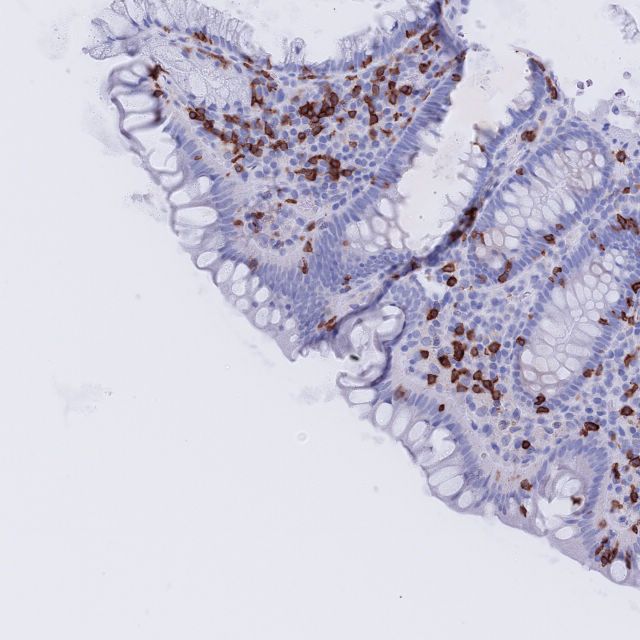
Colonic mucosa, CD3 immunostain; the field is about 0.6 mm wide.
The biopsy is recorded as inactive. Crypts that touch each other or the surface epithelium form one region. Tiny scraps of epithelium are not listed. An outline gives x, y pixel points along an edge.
Epithelium:
118,1 112,10 126,25 115,39 120,54 131,60 109,73 105,92 128,150 165,194 168,224 193,265 207,271 222,296 256,330 271,335 288,359 315,351 359,363 366,352 377,353 377,361 354,375 344,373 335,387 348,406 364,408 362,420 401,445 432,497 458,514 493,516 545,538 583,568 639,590 639,526 624,537 604,515 613,457 602,440 570,436 528,473 505,473 484,458 453,403 395,375 395,351 421,321 430,297 415,278 419,260 399,222 407,198 398,184 421,154 438,153 425,138 441,137 470,49 406,126 369,186 286,258 253,244 242,184 207,150 156,81 164,73 188,101 253,113 266,100 258,78 226,56 151,29 205,41 269,70 326,75 355,72 391,56 426,30 445,0 405,0 401,9 379,15 374,28 343,37 337,54 320,62 306,59 301,37 285,39 283,60 274,62 254,44 248,23 198,0; excluding 539,501 544,499 551,502 555,498 559,500 568,500 571,505 571,512 568,515 555,514 550,519 543,515 539,508; excluding 135,133 153,130 163,124 163,132 170,136 168,141 174,146 171,153 176,158 176,169 170,171 153,168 149,161 150,153 135,136
531,55 526,61 526,88 505,109 509,120 506,123 500,121 495,126 480,124 473,126 474,138 469,145 469,150 465,153 466,157 460,158 458,161 464,167 457,174 457,178 468,183 470,189 466,193 462,191 458,200 452,200 449,196 446,198 446,206 452,212 448,220 452,224 444,233 430,235 429,241 424,245 423,262 428,268 433,267 458,236 466,222 469,210 493,169 497,151 540,108 546,93 548,78 544,64
600,132 583,123 563,127 505,180 467,240 472,282 503,284 525,272 593,210 616,168
639,212 584,235 539,287 513,348 512,390 524,407 558,412 597,373 639,291
Epithelium makes up about 60% of the tissue, in 4 regions, 2 cut by the border.